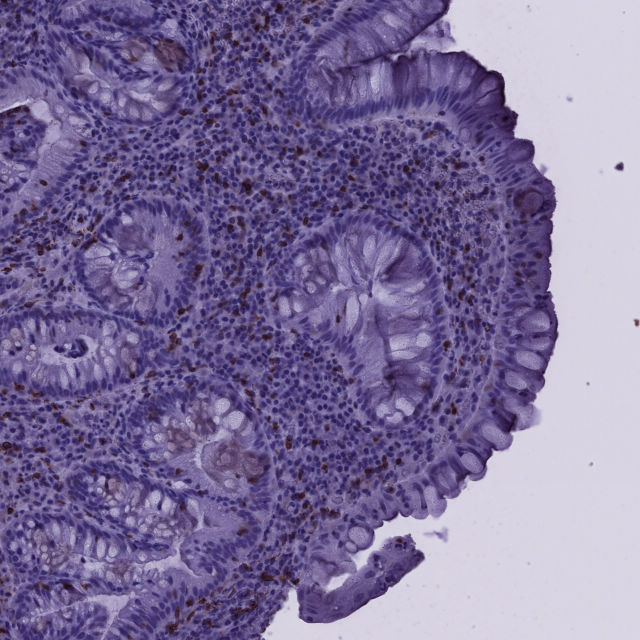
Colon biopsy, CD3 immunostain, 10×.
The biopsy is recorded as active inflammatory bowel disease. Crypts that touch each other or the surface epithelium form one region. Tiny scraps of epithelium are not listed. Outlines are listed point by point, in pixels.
Epithelium:
192,16 139,0 52,4 60,30 45,34 57,78 27,67 0,75 0,238 49,208 98,142 63,87 121,126 152,127 180,109 206,41
452,0 346,0 335,22 320,29 292,63 274,110 284,120 325,127 398,113 442,118 502,195 499,335 478,413 460,442 423,475 357,501 309,544 297,586 299,616 307,623 349,616 424,560 409,535 391,538 360,573 355,557 386,522 439,515 468,481 485,474 543,386 555,348 557,317 549,291 555,187 547,168 533,162 533,142 515,136 518,114 506,103 503,76 463,50 448,50 455,39 444,17
201,218 156,197 119,209 75,253 76,280 100,310 34,308 2,318 0,387 83,399 163,366 167,353 146,328 166,329 192,308 208,265
355,213 273,266 267,304 276,323 335,345 362,414 395,433 416,422 435,396 449,349 448,313 423,242 391,221
237,394 198,380 131,411 132,449 181,488 113,461 68,478 72,500 125,536 42,511 3,533 21,583 11,612 20,639 153,639 221,590 259,543 275,497 261,422
Epithelium makes up about 55% of the tissue, in 5 regions, 4 cut by the border.